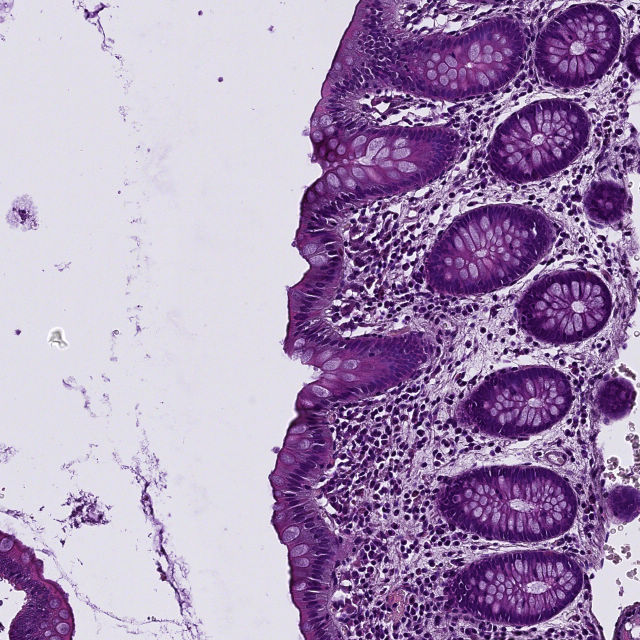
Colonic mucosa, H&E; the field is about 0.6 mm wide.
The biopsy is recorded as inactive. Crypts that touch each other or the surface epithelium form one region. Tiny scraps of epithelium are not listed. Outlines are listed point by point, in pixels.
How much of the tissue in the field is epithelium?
About 50%.
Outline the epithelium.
506,17 463,33 407,37 398,22 407,0 360,0 310,120 322,175 300,204 295,245 308,269 288,293 284,349 318,375 297,396 296,417 269,478 271,521 287,548 290,594 304,639 344,639 331,612 332,577 344,552 318,504 333,445 330,411 409,380 434,349 417,331 351,337 331,324 328,308 345,269 341,227 367,201 436,180 454,163 460,142 445,126 374,124 359,112 358,101 382,89 455,102 502,88 526,51 521,28
583,109 568,99 552,98 515,112 497,129 488,148 494,173 523,184 572,164 590,137 591,124
602,5 573,6 553,19 538,37 535,63 546,80 580,89 606,74 618,54 622,33 617,18
639,34 630,42 626,49 626,66 633,76 639,80
550,220 515,204 470,210 436,240 425,263 427,280 437,292 460,297 507,287 549,251 554,239
594,183 586,195 585,210 592,219 611,226 624,217 629,207 628,194 622,186 612,181
573,390 567,377 549,366 503,369 489,376 455,414 459,423 478,433 531,437 551,430 567,416
594,273 572,269 534,283 517,306 522,328 555,346 598,334 608,323 613,298 604,281
624,379 613,379 608,381 597,394 596,404 603,414 613,420 625,416 634,402 636,394 632,385
437,495 437,506 451,524 508,542 555,538 572,527 579,509 566,480 540,466 471,469 447,479
630,486 618,487 608,497 610,512 619,521 624,523 632,521 639,514 639,492
0,529 0,578 22,591 26,601 9,639 73,639 76,624 67,594 45,577 44,564 31,548
585,577 580,565 566,554 515,550 472,563 444,591 450,604 461,611 523,627 545,622 566,609 581,591